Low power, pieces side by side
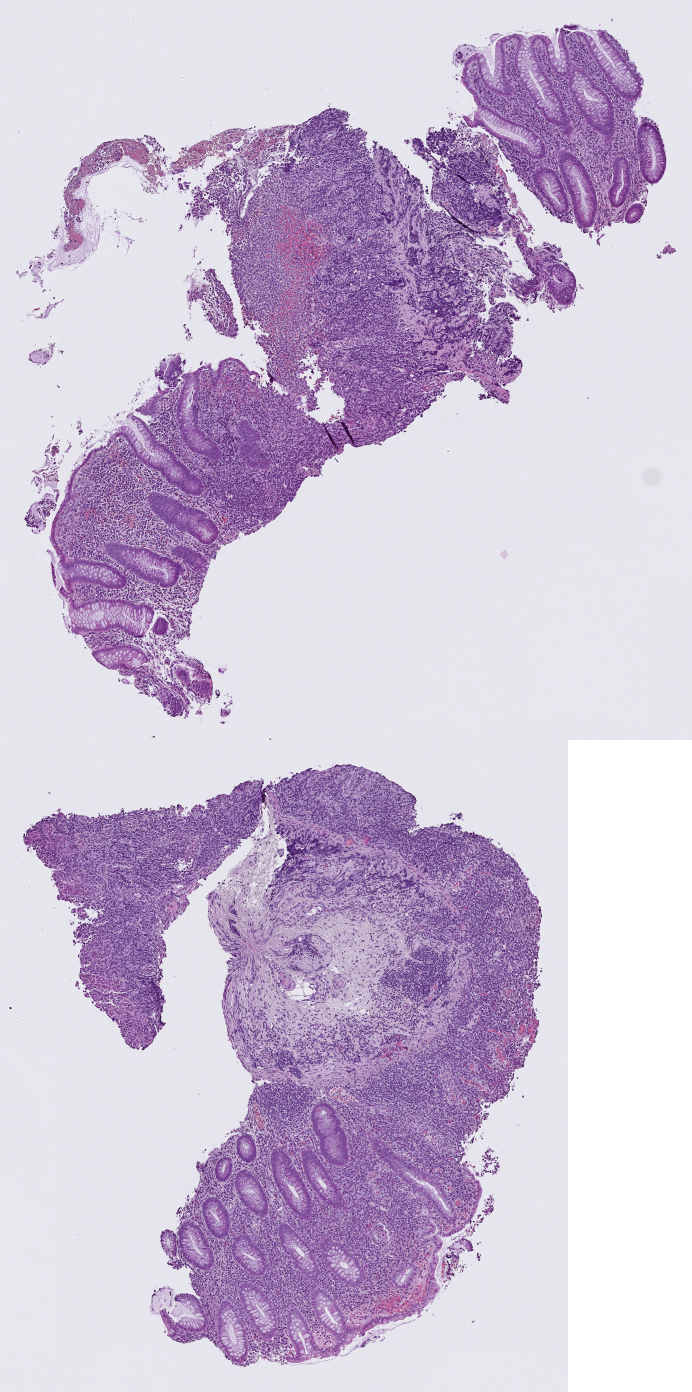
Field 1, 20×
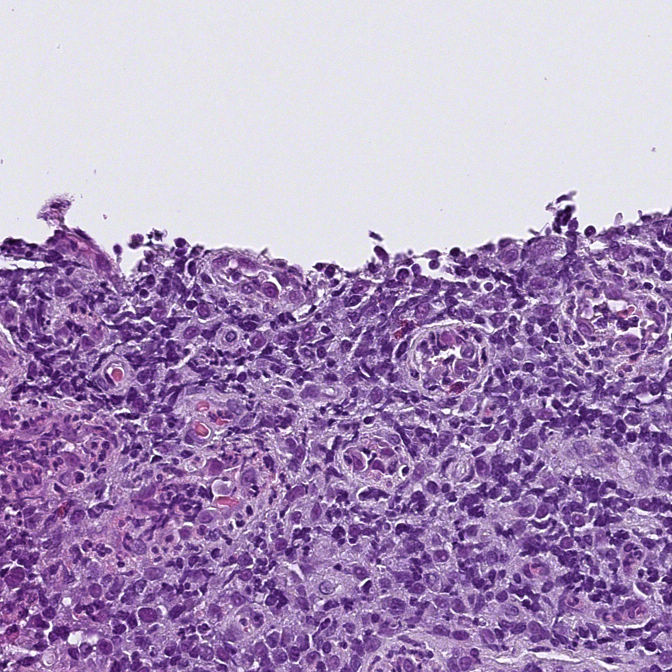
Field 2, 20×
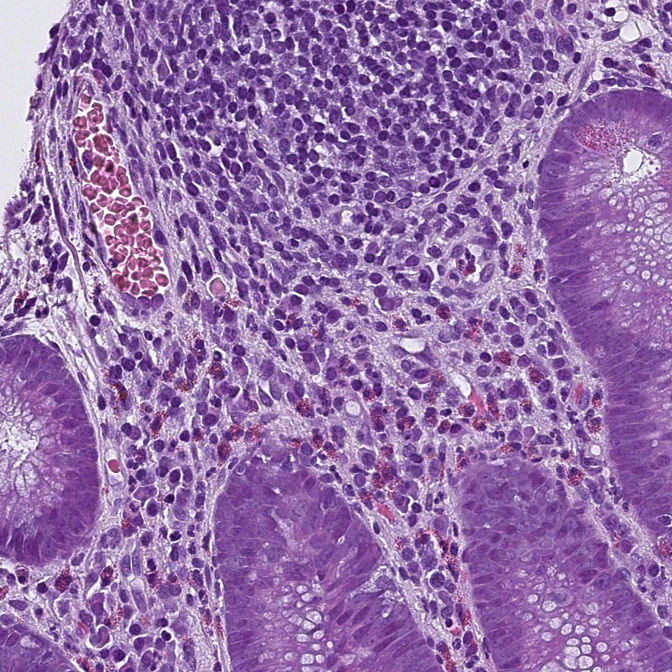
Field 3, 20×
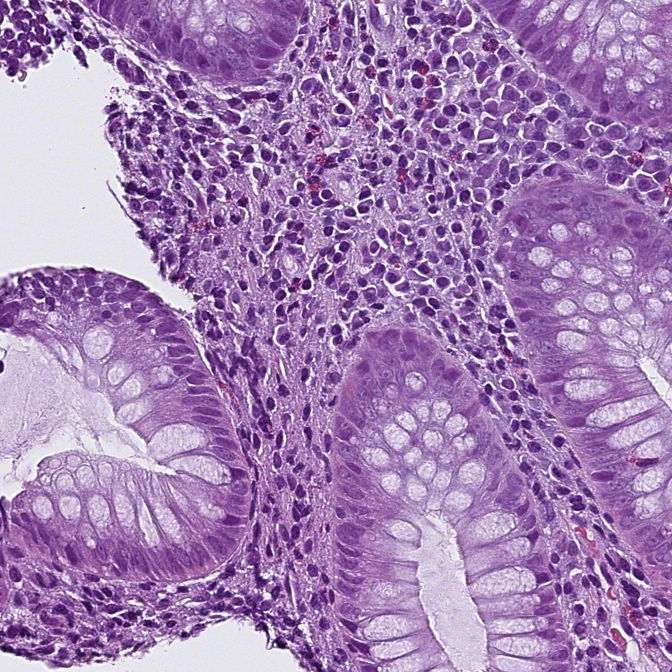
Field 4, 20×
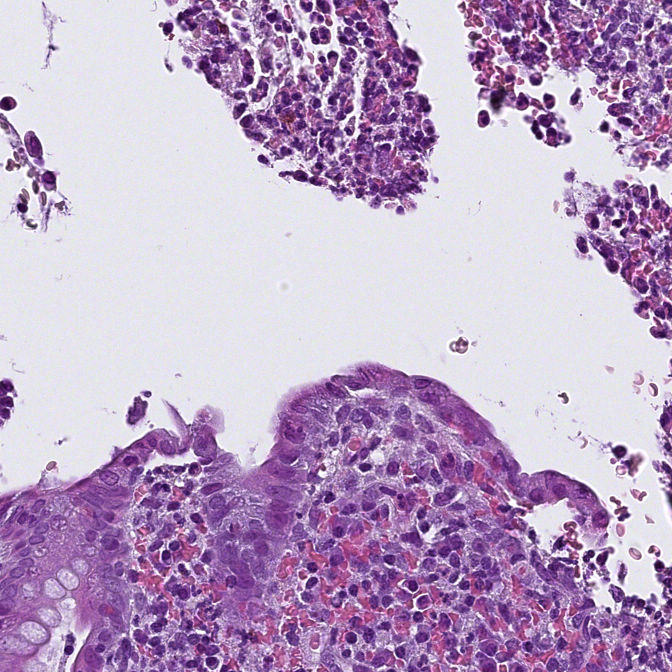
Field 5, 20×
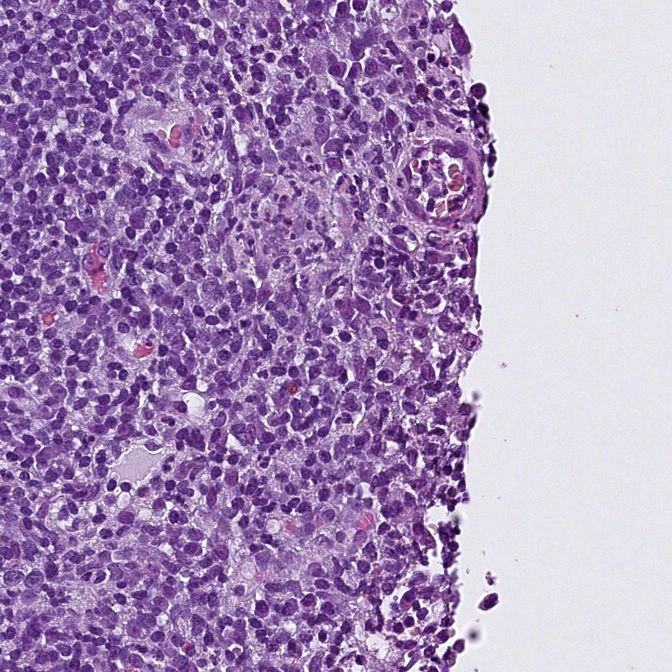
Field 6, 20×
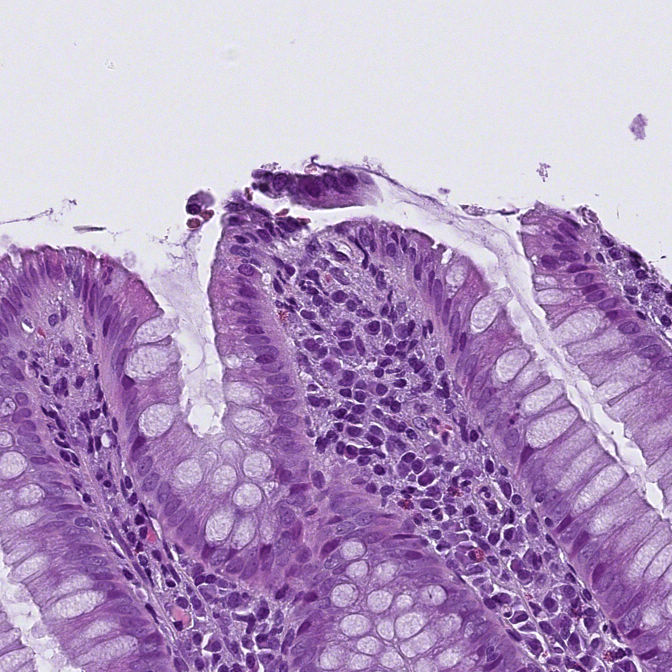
Colon biopsy, hematoxylin and eosin, low and high power.
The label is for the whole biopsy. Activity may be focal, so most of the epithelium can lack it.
Active colitis: neutrophils are present within the epithelium.